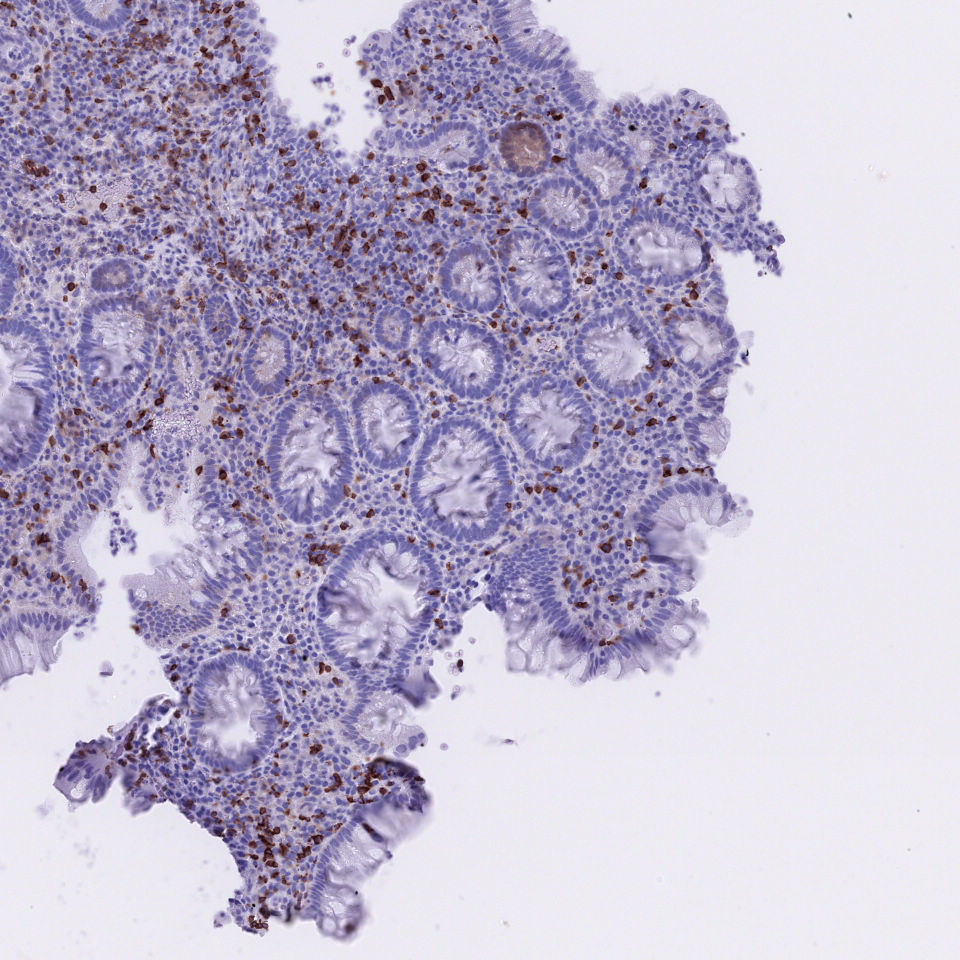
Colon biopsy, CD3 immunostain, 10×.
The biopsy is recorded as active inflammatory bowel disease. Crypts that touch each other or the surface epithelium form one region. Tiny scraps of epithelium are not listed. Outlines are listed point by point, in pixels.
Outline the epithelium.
0,30 0,71 9,74 17,73 32,63 33,46 22,33
65,0 78,22 103,32 123,26 135,6 135,0
452,0 415,0 408,2 400,9 400,15 394,21 389,31 376,30 370,33 360,49 358,64 362,77 366,80 377,79 387,75 393,69 406,68 411,65 413,58 407,53 400,35 402,24 417,9 433,7
488,153 484,133 468,121 447,121 416,136 399,128 378,131 373,135 374,142 381,149 400,153 423,152 433,156 449,170 463,169
480,0 487,3 494,37 511,61 553,83 567,104 585,117 598,116 603,128 601,134 583,133 567,146 565,158 573,179 548,178 528,199 532,217 554,235 580,239 595,227 600,206 620,205 640,169 666,158 678,118 709,120 718,129 727,126 722,109 690,88 648,102 628,94 601,108 590,73 579,68 561,37 539,27 530,0
516,122 501,131 498,149 509,172 529,177 539,172 550,160 551,143 544,129 537,123
0,237 0,347 10,360 5,368 0,362 0,474 27,468 41,453 56,396 51,350 41,329 3,317 13,303 20,267
573,282 566,259 558,248 527,229 509,233 501,241 496,258 479,243 455,247 438,274 445,297 477,313 490,312 500,304 504,275 512,301 522,313 537,319 555,315 567,307 573,294
616,229 613,244 619,261 645,285 678,285 711,263 711,249 701,233 663,208 635,210
708,153 694,175 701,199 721,215 742,215 760,199 754,169 743,156 728,151
123,259 106,261 92,273 90,286 99,295 82,310 77,345 87,396 106,414 123,408 152,371 157,319 136,292 135,271
197,330 188,329 177,334 167,352 169,377 179,390 194,389 207,369 203,339
214,296 204,312 204,324 212,341 220,343 236,327 237,321 230,304 220,296
264,326 251,340 242,369 246,382 255,393 271,396 279,393 289,383 296,370 293,346 288,336 273,326
406,390 387,380 365,383 350,404 352,428 335,398 320,388 306,389 285,406 265,454 278,507 297,523 329,517 350,493 355,443 373,466 401,467 420,432 420,415
387,307 376,318 374,334 381,346 389,351 397,352 404,349 410,341 413,328 412,318 402,308
429,322 416,343 427,368 460,397 481,399 491,394 505,371 504,352 495,337 484,328 461,320
541,374 516,389 505,421 527,460 551,471 568,470 591,450 598,432 596,416 572,382
617,307 593,316 581,327 574,354 595,388 623,400 651,387 663,369 664,357 646,322 631,308
681,307 664,320 663,330 676,359 699,381 696,411 685,422 684,434 692,458 706,464 711,456 722,454 730,437 724,412 740,343 723,314
208,438 137,430 114,443 99,479 67,502 52,527 51,552 74,611 23,608 0,621 0,689 47,665 69,629 98,612 103,583 82,542 126,488 136,491 149,512 167,512 183,494 193,512 193,541 157,563 152,574 124,580 133,612 130,626 150,648 169,649 209,629 229,592 258,573 265,534 253,517 225,500 218,457
452,417 425,437 409,496 418,514 439,534 459,544 493,537 510,515 514,484 494,434 474,418
725,485 693,477 663,483 642,500 632,526 647,559 658,568 656,595 637,623 610,639 592,632 566,605 560,586 565,556 552,533 535,531 515,545 486,597 508,636 508,668 539,675 568,674 579,667 576,679 584,684 613,669 622,678 677,658 694,642 693,625 701,615 680,597 694,588 699,570 685,545 685,533 697,519 720,527 740,511
383,530 361,535 336,560 317,594 316,626 322,648 351,686 352,702 340,720 343,739 365,758 400,763 427,740 422,727 402,721 410,707 424,707 438,692 433,678 415,670 413,662 439,608 443,582 430,553 403,534; excluding 372,568 377,566 390,579 408,589 413,589 415,591 413,596 415,607 419,610 412,615 407,602 400,596 386,601 378,609 371,601 369,592 374,589 377,582 377,577 372,571
55,776 56,789 75,805 101,801 116,779 123,789 124,805 134,814 148,812 156,801 137,769 112,762 99,741 76,745
228,653 205,663 193,683 188,735 201,763 235,774 255,768 269,754 283,711 275,680 262,663; excluding 248,722 249,729 255,734 253,742 243,740 238,745 222,744 221,733 232,727 239,720
417,771 408,770 402,790 358,806 322,850 302,917 314,921 324,936 345,941 356,935 366,911 357,890 346,882 370,878 427,815 431,798
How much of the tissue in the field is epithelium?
About 40%.